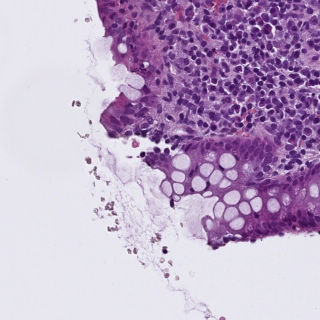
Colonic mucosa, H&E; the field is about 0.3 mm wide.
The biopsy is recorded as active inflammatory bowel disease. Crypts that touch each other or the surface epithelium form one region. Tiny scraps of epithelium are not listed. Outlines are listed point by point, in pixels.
Epithelium:
95,0 115,62 139,79 102,112 102,125 114,139 158,106 161,66 147,32 122,15 120,0
319,163 270,178 279,146 264,133 196,138 150,153 143,161 163,174 159,187 168,198 213,201 201,223 219,247 319,231
Epithelium makes up about 35% of the tissue, in 2 regions, 2 cut by the border.